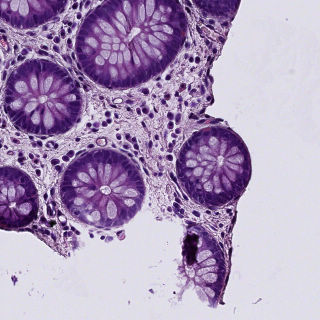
Colonic mucosa, H&E; the field is about 0.3 mm wide.
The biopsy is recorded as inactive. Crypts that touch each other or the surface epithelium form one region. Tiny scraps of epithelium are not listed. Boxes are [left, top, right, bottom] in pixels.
Epithelium makes up about 50% of the tissue, in 8 regions, 4 cut by the border.
Epithelium:
[0, 0, 68, 30]
[3, 59, 84, 137]
[75, 0, 189, 91]
[175, 126, 253, 209]
[192, 0, 241, 19]
[0, 166, 40, 231]
[60, 149, 147, 229]
[182, 228, 228, 303]